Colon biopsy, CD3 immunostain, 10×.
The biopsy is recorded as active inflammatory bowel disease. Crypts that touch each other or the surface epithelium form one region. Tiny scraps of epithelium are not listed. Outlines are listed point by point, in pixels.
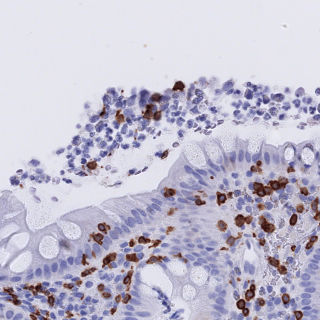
Epithelium makes up about 40% of the tissue, in 3 regions, 3 cut by the border.
Epithelium:
319,138 278,145 265,139 254,145 238,135 229,145 218,136 203,139 180,153 155,188 73,209 41,228 29,226 25,204 3,189 0,285 62,278 102,260 137,233 167,223 169,239 163,250 144,263 163,270 172,293 189,309 187,319 227,319 231,287 223,252 233,238 217,214 215,186 245,171 319,179
319,240 299,276 297,319 319,319
138,270 134,273 130,286 122,297 120,307 110,319 157,318 159,304 150,293 148,285 143,281